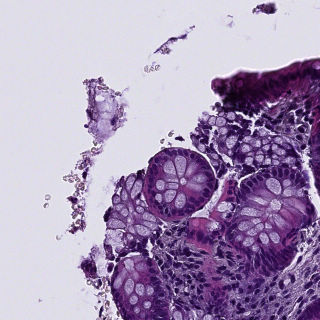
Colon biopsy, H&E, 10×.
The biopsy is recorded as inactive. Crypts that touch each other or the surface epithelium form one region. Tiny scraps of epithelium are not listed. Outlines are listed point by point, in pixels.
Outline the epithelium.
319,58 220,82 216,109 204,112 190,134 196,152 164,149 144,173 117,183 104,220 123,243 109,280 123,319 229,319 229,295 220,284 171,304 150,255 157,220 182,221 181,235 196,246 230,247 259,281 295,258 316,214 310,179 295,149 255,127 254,119 292,94 306,101 314,114 310,163 319,196; excluding 234,168 238,175 238,179 235,180 230,178 226,180 223,184 224,190 222,195 214,207 206,216 195,217 194,214 202,209 211,200 217,187 216,179 224,174 228,168
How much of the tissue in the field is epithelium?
About 60%.